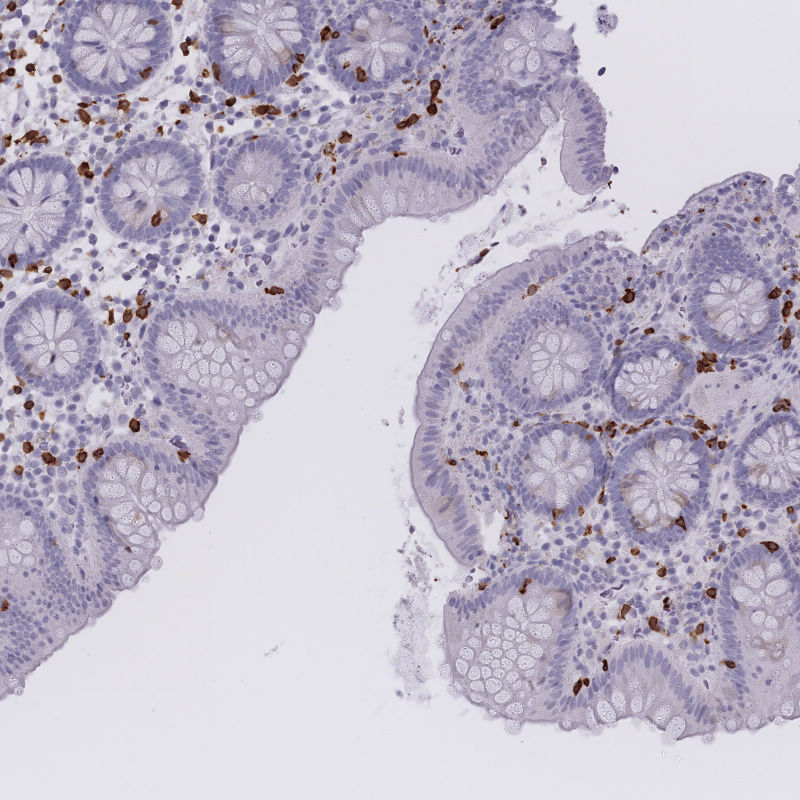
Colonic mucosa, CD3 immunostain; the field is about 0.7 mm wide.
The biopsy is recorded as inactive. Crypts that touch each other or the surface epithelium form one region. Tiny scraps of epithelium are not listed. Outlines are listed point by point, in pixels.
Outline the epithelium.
554,9 535,1 506,12 459,59 453,102 471,141 463,158 416,150 364,162 331,193 300,259 273,270 263,289 179,298 149,321 141,364 154,415 136,437 100,448 81,476 90,567 75,564 39,507 0,494 0,702 136,590 162,534 206,507 239,432 281,392 317,317 344,290 365,231 469,210 559,126 566,186 578,195 608,186 608,115 578,73 574,29 557,27
62,27 56,55 66,82 94,97 135,92 163,69 173,48 174,27 159,0 82,0
212,0 203,32 216,85 243,101 262,100 290,85 313,50 319,19 314,1
408,1 366,0 341,22 324,61 343,91 384,91 413,72 426,46 426,25
71,160 31,155 1,172 0,271 38,269 79,229 85,191
196,145 153,138 116,157 101,177 97,196 100,217 113,235 155,245 182,230 205,203 207,174
270,134 246,137 213,177 213,206 238,230 259,234 294,211 305,176 298,153 288,140
606,229 538,248 471,287 436,334 417,376 410,489 438,540 467,571 484,567 489,555 478,506 448,456 445,429 470,358 482,346 498,398 523,414 560,412 600,386 616,415 642,423 666,415 699,375 693,351 668,337 651,340 606,367 604,341 589,319 558,295 540,293 608,251 618,239
711,233 686,261 688,320 711,352 728,357 761,353 776,339 783,322 782,293 737,238
40,289 8,316 2,351 21,385 46,396 69,395 92,379 107,332 78,298
507,461 516,495 535,518 568,524 606,496 624,538 653,554 683,544 711,507 715,460 704,439 682,427 646,432 611,461 583,424 547,422 525,433
777,411 754,427 734,454 732,485 749,506 778,510 799,500 799,418
799,571 772,541 727,560 712,686 646,640 618,649 590,675 575,660 575,584 550,567 450,592 441,613 443,665 456,693 501,720 510,735 527,724 598,736 626,719 677,742 756,733 799,719
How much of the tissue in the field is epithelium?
About 60%.